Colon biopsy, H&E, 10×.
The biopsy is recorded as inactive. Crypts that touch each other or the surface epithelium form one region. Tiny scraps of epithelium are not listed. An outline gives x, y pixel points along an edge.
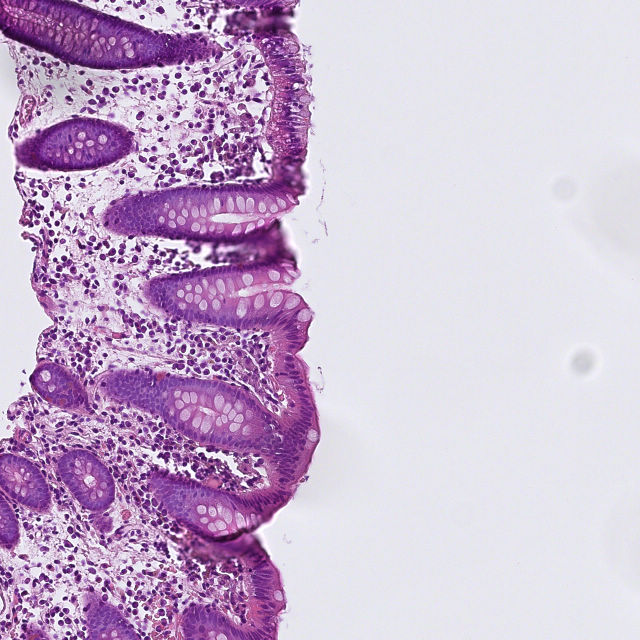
Epithelium:
(0, 0) (5, 36) (74, 66) (119, 71) (191, 64) (212, 50) (201, 34) (158, 33) (73, 1)
(134, 138) (117, 123) (76, 116) (29, 138) (17, 157) (25, 166) (42, 171) (93, 171) (127, 156)
(219, 0) (259, 13) (253, 36) (273, 87) (270, 115) (264, 124) (264, 140) (272, 150) (271, 157) (263, 160) (270, 167) (269, 176) (252, 182) (187, 185) (127, 195) (110, 205) (102, 223) (110, 232) (126, 237) (257, 248) (260, 256) (255, 260) (158, 276) (147, 284) (144, 295) (153, 308) (180, 322) (269, 332) (274, 343) (273, 376) (286, 404) (277, 415) (251, 394) (220, 379) (142, 369) (111, 372) (101, 382) (101, 390) (115, 403) (160, 417) (193, 441) (255, 454) (265, 462) (266, 483) (249, 492) (235, 493) (166, 469) (153, 473) (150, 486) (170, 516) (216, 554) (239, 560) (246, 573) (248, 616) (236, 623) (210, 605) (193, 604) (180, 623) (183, 638) (278, 639) (287, 601) (284, 583) (256, 531) (293, 497) (321, 438) (309, 369) (299, 354) (308, 341) (313, 313) (291, 288) (299, 276) (298, 261) (288, 246) (281, 218) (298, 204) (306, 189) (303, 164) (312, 97) (301, 48) (289, 21) (299, 0)
(35, 369) (30, 383) (48, 403) (73, 412) (86, 412) (94, 406) (91, 394) (76, 376) (58, 363) (43, 363)
(14, 453) (0, 455) (0, 545) (9, 550) (21, 536) (21, 527) (9, 500) (40, 513) (49, 508) (52, 500) (49, 484) (39, 466)
(67, 450) (56, 463) (60, 478) (79, 504) (93, 514) (96, 527) (103, 532) (109, 531) (113, 520) (102, 514) (116, 498) (111, 470) (92, 451)
(86, 596) (84, 612) (87, 639) (141, 639) (130, 622) (104, 595) (91, 592)
Epithelium makes up about 45% of the tissue, in 7 regions, 4 cut by the border.